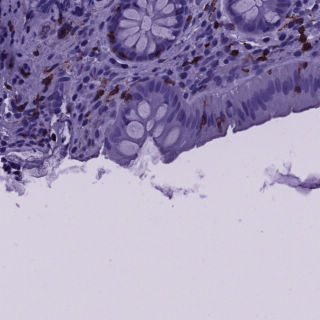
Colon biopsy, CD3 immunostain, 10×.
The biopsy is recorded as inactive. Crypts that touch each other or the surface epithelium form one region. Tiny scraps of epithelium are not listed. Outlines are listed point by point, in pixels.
Epithelium:
(27, 0) (29, 2) (29, 4) (38, 12) (56, 13) (66, 15) (87, 14) (108, 1) (108, 0)
(319, 60) (286, 63) (231, 89) (190, 100) (165, 79) (138, 83) (125, 94) (106, 132) (106, 154) (129, 169) (151, 145) (163, 160) (172, 161) (231, 131) (318, 108)
(119, 0) (107, 27) (108, 43) (117, 56) (130, 62) (148, 62) (174, 45) (185, 24) (187, 0)
(224, 0) (224, 9) (235, 26) (244, 34) (254, 36) (276, 29) (291, 5) (291, 0)
Epithelium makes up about 40% of the tissue, in 4 regions, 4 cut by the border.